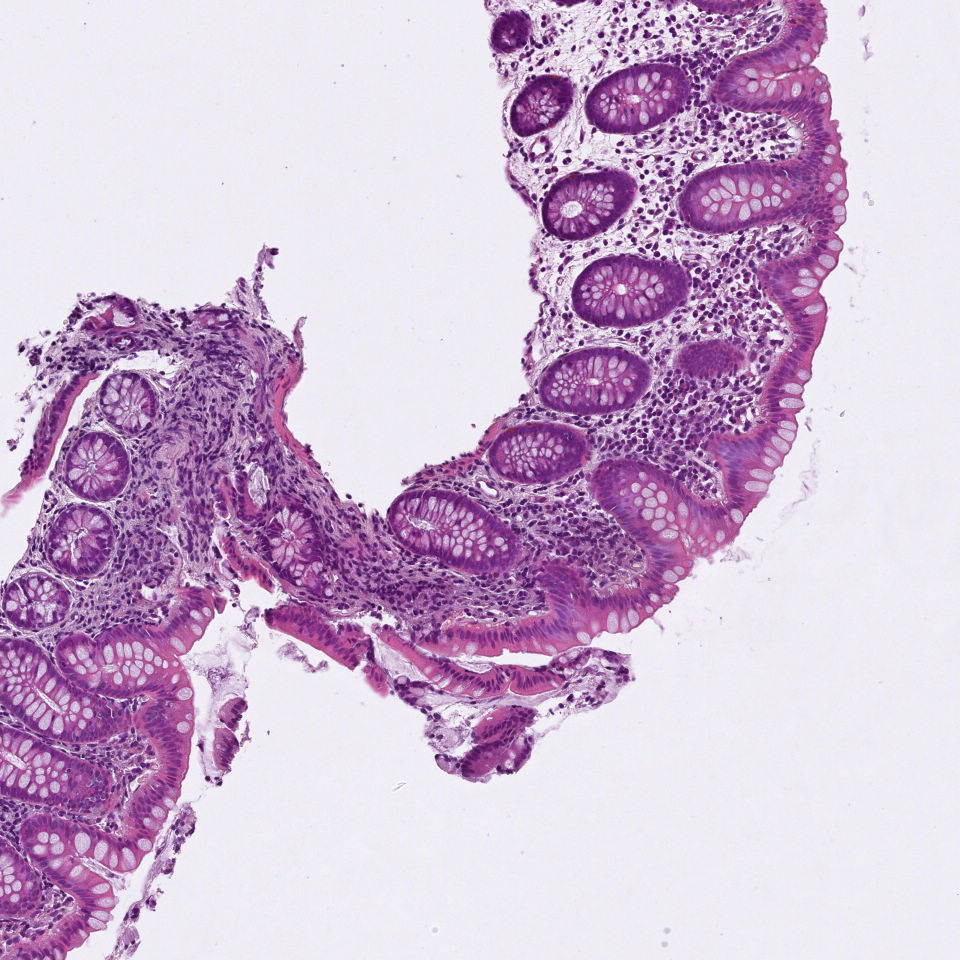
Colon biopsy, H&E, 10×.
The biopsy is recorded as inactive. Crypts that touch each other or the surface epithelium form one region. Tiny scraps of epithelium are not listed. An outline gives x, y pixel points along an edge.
Epithelium:
(820, 0) (782, 0) (787, 22) (781, 37) (736, 58) (714, 86) (716, 96) (737, 110) (787, 118) (800, 137) (799, 153) (785, 163) (711, 168) (696, 176) (679, 198) (686, 221) (709, 234) (796, 223) (809, 235) (798, 254) (772, 262) (760, 273) (763, 288) (788, 323) (790, 337) (767, 379) (756, 427) (746, 434) (718, 435) (709, 444) (722, 473) (722, 497) (700, 500) (668, 472) (637, 458) (603, 462) (592, 474) (590, 490) (644, 550) (646, 570) (635, 585) (593, 589) (581, 571) (554, 562) (541, 578) (549, 597) (542, 615) (503, 624) (405, 631) (373, 624) (372, 632) (413, 666) (421, 679) (394, 676) (377, 659) (371, 637) (359, 625) (335, 626) (325, 617) (321, 605) (340, 598) (341, 591) (326, 572) (317, 516) (302, 502) (289, 500) (272, 510) (252, 546) (263, 566) (239, 548) (232, 534) (221, 540) (237, 574) (269, 591) (278, 587) (287, 596) (283, 604) (264, 613) (268, 627) (350, 670) (364, 661) (361, 672) (377, 692) (395, 693) (416, 709) (425, 706) (428, 695) (469, 704) (510, 694) (532, 696) (556, 690) (573, 678) (596, 651) (590, 645) (595, 637) (638, 627) (673, 600) (677, 584) (690, 575) (698, 558) (734, 541) (768, 494) (775, 470) (796, 439) (796, 415) (805, 407) (804, 386) (812, 377) (813, 357) (828, 319) (820, 289) (844, 246) (837, 231) (847, 216) (847, 164) (841, 155) (838, 124) (831, 118) (830, 84) (813, 64) (827, 37) (827, 13); excluding (551, 658) (546, 664) (539, 666) (495, 665) (487, 671) (467, 669) (460, 666) (455, 661) (457, 657) (464, 654) (470, 657) (497, 657) (501, 655) (505, 649) (510, 653) (539, 654) (549, 656)
(521, 11) (508, 11) (493, 25) (490, 44) (499, 53) (515, 52) (527, 42) (532, 22)
(568, 79) (560, 75) (542, 75) (523, 89) (510, 110) (510, 124) (518, 135) (527, 138) (553, 129) (569, 114) (575, 91)
(686, 76) (679, 68) (662, 63) (632, 65) (609, 75) (591, 91) (585, 113) (592, 124) (609, 134) (645, 132) (681, 109) (690, 91)
(663, 2) (669, 8) (681, 3) (690, 3) (710, 13) (734, 14) (750, 9) (766, 0) (663, 0)
(636, 182) (617, 169) (575, 172) (560, 179) (542, 202) (545, 228) (551, 235) (568, 242) (579, 242) (602, 233) (633, 204)
(572, 307) (589, 323) (635, 328) (668, 315) (687, 297) (690, 287) (682, 269) (665, 260) (613, 255) (591, 263) (578, 276)
(98, 372) (87, 368) (77, 372) (55, 395) (33, 436) (33, 446) (23, 463) (22, 481) (18, 488) (25, 488) (48, 468) (77, 397) (99, 376)
(94, 301) (82, 316) (81, 328) (116, 349) (131, 347) (138, 338) (141, 323) (136, 305) (119, 295) (104, 296)
(116, 371) (105, 379) (98, 391) (100, 409) (107, 422) (119, 432) (134, 437) (147, 433) (156, 424) (160, 412) (156, 390) (144, 376) (133, 370)
(192, 311) (194, 318) (209, 328) (232, 327) (240, 318) (239, 312) (232, 307) (211, 308) (197, 306)
(651, 370) (644, 360) (620, 347) (589, 347) (554, 362) (543, 375) (539, 396) (546, 407) (562, 413) (618, 412) (646, 391)
(676, 359) (676, 364) (686, 374) (703, 380) (730, 372) (740, 360) (736, 350) (717, 340) (690, 344)
(91, 504) (72, 506) (50, 528) (46, 544) (51, 565) (79, 579) (91, 579) (105, 566) (116, 539) (110, 517)
(86, 432) (77, 437) (64, 464) (64, 480) (83, 499) (90, 502) (108, 501) (116, 497) (128, 481) (129, 457) (113, 435) (103, 431)
(246, 461) (224, 474) (221, 488) (228, 509) (241, 521) (251, 525) (261, 521) (265, 515) (273, 487) (270, 475) (263, 466) (254, 461)
(388, 510) (388, 526) (403, 547) (464, 573) (505, 571) (521, 556) (517, 535) (459, 493) (408, 490)
(589, 443) (572, 427) (526, 423) (507, 429) (491, 444) (489, 463) (505, 479) (541, 485) (580, 468) (589, 455)
(210, 586) (187, 585) (161, 625) (131, 623) (97, 636) (68, 637) (56, 649) (56, 667) (30, 641) (0, 642) (0, 702) (28, 727) (72, 745) (99, 741) (130, 723) (128, 710) (105, 698) (143, 697) (137, 724) (155, 746) (158, 762) (133, 794) (119, 836) (49, 815) (23, 827) (26, 853) (76, 906) (45, 938) (17, 946) (5, 959) (66, 959) (113, 918) (115, 876) (133, 872) (153, 850) (181, 796) (196, 728) (195, 692) (181, 657) (224, 607)
(42, 572) (23, 575) (9, 585) (2, 596) (5, 615) (19, 628) (39, 631) (56, 625) (67, 615) (71, 604) (69, 592) (59, 581)
(0, 725) (0, 794) (78, 812) (100, 809) (114, 798) (104, 769)
(242, 696) (230, 699) (221, 707) (217, 714) (217, 725) (214, 729) (214, 739) (212, 742) (212, 756) (215, 767) (220, 770) (226, 770) (231, 766) (239, 749) (239, 740) (235, 732) (239, 728) (239, 722) (248, 707) (246, 700)
(534, 710) (511, 705) (489, 713) (472, 730) (470, 750) (461, 759) (438, 754) (434, 759) (437, 766) (470, 781) (489, 773) (516, 772) (529, 759) (535, 742) (528, 732) (536, 720)
(0, 838) (0, 915) (21, 917) (36, 908) (43, 887) (34, 870)
Epithelium makes up about 50% of the tissue, in 24 regions, 5 cut by the border.